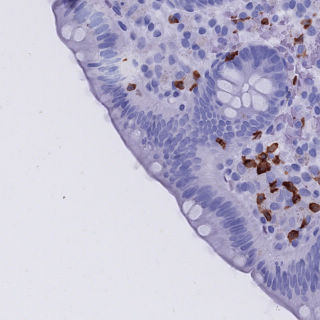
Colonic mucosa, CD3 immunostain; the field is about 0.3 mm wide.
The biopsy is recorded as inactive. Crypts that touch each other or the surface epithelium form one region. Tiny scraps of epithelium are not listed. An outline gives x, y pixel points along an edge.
Epithelium:
50,0 56,35 146,175 174,198 196,237 231,269 248,274 275,305 296,319 319,319 319,235 299,255 274,253 218,171 222,155 257,139 280,114 292,82 285,57 267,44 250,43 225,55 186,101 174,104 148,96 124,70 127,39 99,0
171,0 178,9 185,12 216,9 239,0
Epithelium makes up about 55% of the tissue, in 2 regions, 2 cut by the border.